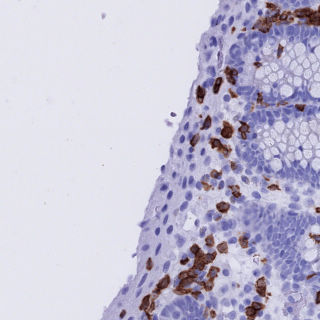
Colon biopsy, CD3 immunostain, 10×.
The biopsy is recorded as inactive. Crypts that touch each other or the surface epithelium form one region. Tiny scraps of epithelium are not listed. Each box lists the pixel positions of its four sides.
Epithelium:
left=224, top=20, right=319, bottom=191
left=232, top=201, right=319, bottom=287
left=159, top=295, right=212, bottom=319
Epithelium makes up about 40% of the tissue, in 3 regions, 3 cut by the border.